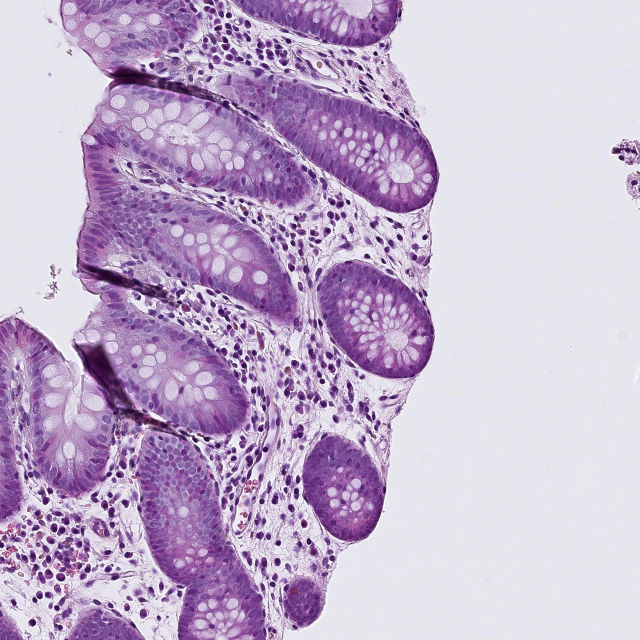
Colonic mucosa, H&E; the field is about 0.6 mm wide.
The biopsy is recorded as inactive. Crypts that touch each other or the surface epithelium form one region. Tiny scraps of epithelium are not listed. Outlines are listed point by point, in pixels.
Epithelium makes up about 55% of the tissue, in 9 regions, 5 cut by the border.
Epithelium:
(183, 0) (60, 0) (64, 29) (110, 79) (81, 139) (89, 206) (76, 273) (99, 302) (71, 340) (84, 371) (79, 382) (74, 364) (15, 317) (0, 322) (0, 523) (19, 513) (24, 497) (10, 412) (17, 355) (29, 379) (35, 463) (73, 500) (102, 480) (122, 408) (136, 403) (208, 436) (231, 434) (247, 419) (247, 395) (195, 333) (132, 303) (113, 257) (152, 260) (277, 323) (299, 324) (290, 275) (255, 229) (206, 205) (153, 197) (118, 168) (119, 157) (133, 157) (197, 186) (282, 207) (312, 193) (292, 156) (226, 102) (197, 87) (169, 90) (138, 67) (197, 33) (198, 17); excluding (79, 382) (81, 384) (79, 402) (77, 405) (77, 414) (81, 417) (88, 417) (93, 421) (93, 425) (90, 428) (87, 428) (83, 423) (74, 419) (70, 422) (67, 422) (65, 419) (65, 412) (70, 395)
(231, 0) (261, 22) (359, 49) (381, 41) (395, 28) (402, 0) (371, 0) (370, 11) (359, 17) (348, 12) (352, 0)
(233, 81) (241, 104) (374, 206) (405, 214) (433, 199) (440, 178) (434, 151) (403, 121) (359, 100) (257, 69)
(333, 266) (319, 282) (318, 301) (334, 341) (365, 371) (389, 380) (415, 377) (434, 347) (435, 329) (424, 306) (404, 283) (369, 264) (350, 260)
(151, 432) (138, 456) (141, 519) (158, 566) (186, 590) (178, 639) (266, 639) (262, 598) (228, 539) (207, 466) (184, 437)
(334, 435) (319, 442) (307, 457) (302, 473) (304, 497) (333, 536) (357, 542) (375, 529) (385, 489) (368, 453)
(0, 609) (0, 639) (23, 639) (12, 620)
(68, 639) (144, 638) (138, 632) (110, 613) (94, 608) (89, 610) (78, 620)
(301, 578) (292, 584) (284, 600) (284, 607) (293, 621) (305, 626) (319, 617) (325, 601) (315, 583)